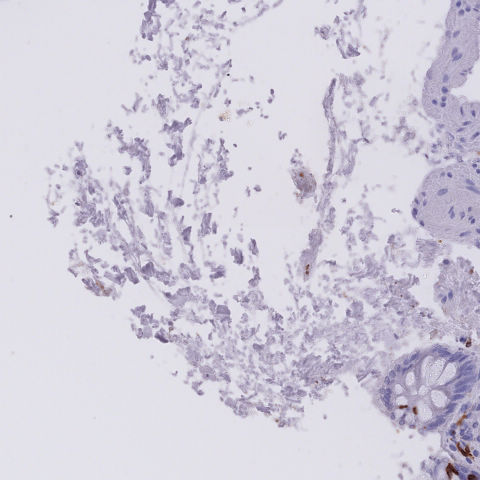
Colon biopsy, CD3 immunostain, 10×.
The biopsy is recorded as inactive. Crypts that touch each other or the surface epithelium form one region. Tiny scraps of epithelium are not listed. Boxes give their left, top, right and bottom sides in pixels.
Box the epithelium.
left=373, top=343, right=479, bottom=437
left=419, top=453, right=479, bottom=479
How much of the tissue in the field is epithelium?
About 10%.